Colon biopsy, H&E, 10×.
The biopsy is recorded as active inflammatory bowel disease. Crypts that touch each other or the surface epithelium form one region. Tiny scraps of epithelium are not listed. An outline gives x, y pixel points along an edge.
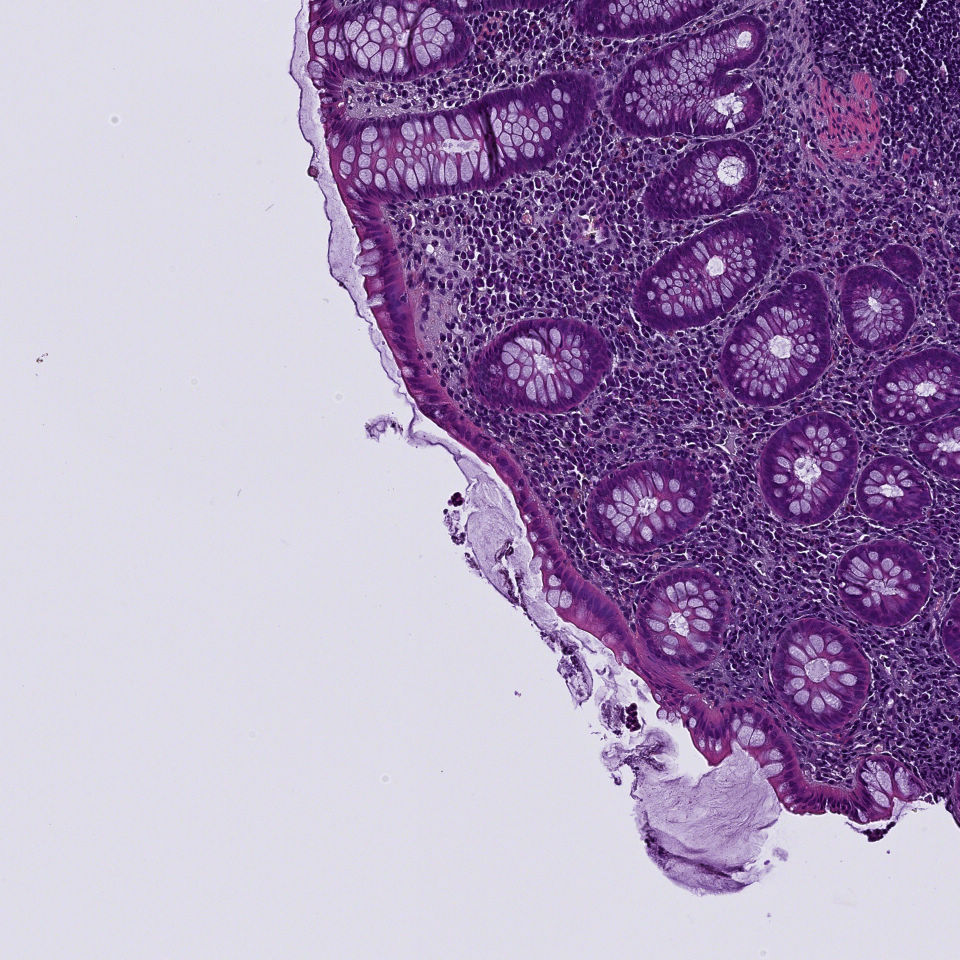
Epithelium:
(308, 0) (306, 72) (320, 100) (334, 180) (358, 239) (355, 262) (366, 303) (419, 411) (489, 466) (512, 496) (544, 599) (560, 618) (592, 635) (639, 676) (657, 713) (681, 723) (711, 765) (736, 748) (747, 753) (787, 810) (842, 815) (862, 825) (883, 823) (898, 807) (923, 796) (927, 788) (914, 768) (889, 755) (863, 760) (850, 789) (813, 783) (803, 776) (785, 734) (766, 712) (749, 701) (712, 709) (692, 691) (682, 674) (715, 658) (730, 609) (724, 586) (704, 570) (673, 570) (646, 590) (636, 618) (637, 646) (615, 605) (564, 558) (513, 460) (458, 411) (424, 364) (415, 309) (383, 206) (489, 189) (542, 169) (584, 130) (596, 84) (585, 73) (551, 73) (466, 106) (357, 117) (348, 110) (344, 85) (357, 79) (403, 83) (450, 67) (471, 44) (465, 16) (539, 10) (559, 0) (370, 0) (347, 8) (335, 0)
(576, 23) (595, 38) (659, 35) (708, 13) (720, 0) (587, 0)
(765, 25) (754, 15) (739, 15) (641, 58) (607, 102) (612, 118) (637, 137) (749, 129) (762, 117) (765, 101) (754, 80) (738, 71) (765, 48)
(781, 224) (763, 213) (744, 213) (673, 249) (642, 278) (634, 300) (639, 314) (655, 329) (670, 332) (729, 311) (767, 275)
(754, 154) (735, 139) (697, 147) (651, 183) (643, 199) (647, 215) (655, 220) (688, 220) (745, 203) (760, 180)
(904, 245) (890, 246) (874, 265) (853, 270) (842, 285) (840, 310) (846, 330) (864, 350) (877, 352) (897, 345) (915, 320) (908, 287) (918, 282) (923, 266)
(612, 357) (605, 340) (581, 322) (562, 315) (531, 319) (478, 354) (469, 379) (486, 404) (554, 414) (581, 402) (609, 370)
(814, 275) (794, 274) (728, 338) (720, 368) (738, 400) (767, 408) (808, 389) (828, 366) (829, 299)
(898, 359) (874, 385) (877, 413) (900, 426) (918, 426) (911, 442) (918, 460) (938, 475) (959, 479) (959, 416) (942, 417) (959, 408) (959, 357) (928, 349)
(708, 480) (678, 460) (634, 464) (602, 481) (590, 495) (589, 525) (599, 542) (615, 551) (652, 550) (704, 518) (712, 501)
(826, 412) (784, 426) (769, 441) (760, 462) (764, 497) (775, 513) (796, 525) (819, 523) (845, 498) (856, 469) (855, 435) (843, 420)
(874, 460) (863, 471) (857, 485) (857, 499) (863, 511) (889, 525) (915, 520) (930, 500) (930, 491) (923, 476) (897, 455) (885, 455)
(802, 619) (786, 630) (772, 666) (774, 687) (792, 714) (827, 731) (855, 716) (865, 700) (871, 674) (854, 642) (839, 628)
(861, 545) (842, 559) (836, 572) (841, 597) (857, 615) (876, 625) (905, 623) (930, 591) (922, 558) (900, 541)
(959, 596) (948, 612) (942, 629) (943, 642) (952, 658) (959, 664)
Epithelium makes up about 40% of the tissue, in 15 regions, 4 cut by the border.